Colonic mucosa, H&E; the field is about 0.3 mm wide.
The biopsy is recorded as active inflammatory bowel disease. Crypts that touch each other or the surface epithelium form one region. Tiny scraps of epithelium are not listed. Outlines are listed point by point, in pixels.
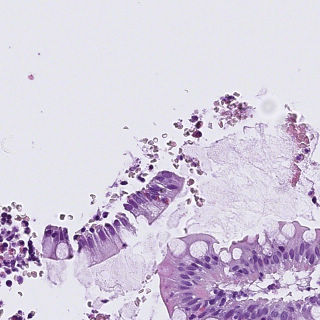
Epithelium:
182,178 173,171 161,171 143,189 128,197 123,205 124,210 111,222 92,227 83,234 70,237 64,228 48,227 41,241 45,257 59,261 84,255 91,265 112,257 126,247 122,237 124,231 136,231 126,213 135,219 141,216 148,223 154,223 181,193 184,185
319,230 307,239 306,227 295,225 289,234 281,222 275,231 263,233 262,242 258,235 246,237 218,251 214,247 217,241 209,234 183,236 183,249 169,249 158,267 162,299 171,314 181,312 183,319 319,319 319,294 297,300 229,304 218,288 219,284 245,284 286,271 313,269 319,264
Epithelium makes up about 40% of the tissue, in 2 regions, 1 cut by the border.